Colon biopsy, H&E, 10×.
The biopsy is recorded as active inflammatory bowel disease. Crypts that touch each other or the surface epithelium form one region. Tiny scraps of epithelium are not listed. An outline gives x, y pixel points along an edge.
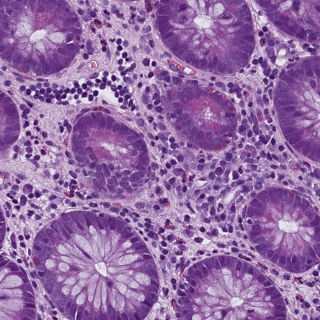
Epithelium:
(0, 89) (0, 156) (4, 156) (19, 136) (21, 124) (15, 103)
(0, 0) (0, 56) (8, 65) (40, 77) (56, 75) (72, 65) (83, 31) (66, 0)
(81, 117) (73, 129) (71, 148) (87, 186) (106, 199) (138, 195) (146, 184) (151, 160) (142, 135) (102, 111)
(155, 27) (163, 43) (189, 66) (225, 76) (249, 62) (257, 41) (254, 19) (245, 0) (161, 0)
(172, 90) (166, 97) (168, 120) (182, 139) (207, 151) (220, 150) (231, 141) (237, 128) (237, 112) (228, 98) (198, 85) (186, 84)
(255, 0) (282, 33) (303, 42) (319, 43) (319, 0)
(313, 56) (282, 73) (274, 93) (274, 107) (286, 141) (296, 151) (319, 163) (319, 56)
(0, 204) (0, 319) (37, 319) (37, 297) (26, 272) (4, 253) (7, 222)
(35, 237) (32, 259) (39, 280) (68, 319) (144, 319) (157, 302) (161, 280) (155, 260) (123, 220) (96, 211) (72, 211)
(178, 287) (177, 319) (289, 319) (272, 279) (236, 257) (218, 255) (195, 264)
(267, 188) (246, 209) (250, 241) (276, 266) (295, 274) (305, 272) (319, 261) (319, 214) (301, 194) (280, 186)
Epithelium makes up about 50% of the tissue, in 11 regions, 9 cut by the border.